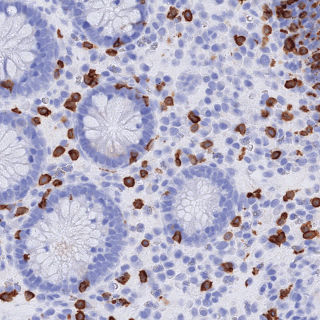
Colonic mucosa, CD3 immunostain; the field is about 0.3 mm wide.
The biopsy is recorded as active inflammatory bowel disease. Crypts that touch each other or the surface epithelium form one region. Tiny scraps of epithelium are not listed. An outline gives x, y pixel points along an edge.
Epithelium:
17,110 0,111 0,130 13,132 24,151 22,161 12,161 4,168 7,184 4,186 0,182 0,206 23,199 47,168 48,145 33,117
0,0 0,99 36,95 50,85 58,68 53,27 34,6
57,0 73,25 105,48 135,41 148,19 147,0
123,83 95,88 76,113 75,133 82,149 95,163 111,169 137,162 150,149 156,129 148,98
108,193 93,184 47,194 34,208 13,247 25,285 45,294 77,295 119,264 128,222; excluding 76,203 89,217 89,225 99,232 96,242 84,247 89,258 76,259 75,265 68,271 46,271 39,260 39,253 51,253 52,217 63,216 62,205 65,201 70,205
217,165 190,165 163,193 164,226 181,244 199,247 214,239 246,203 234,181
Epithelium makes up about 30% of the tissue, in 6 regions, 3 cut by the border.